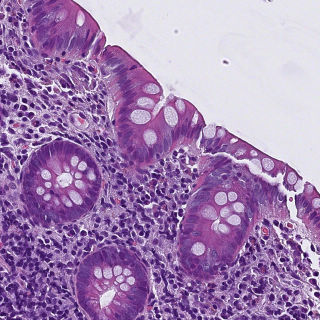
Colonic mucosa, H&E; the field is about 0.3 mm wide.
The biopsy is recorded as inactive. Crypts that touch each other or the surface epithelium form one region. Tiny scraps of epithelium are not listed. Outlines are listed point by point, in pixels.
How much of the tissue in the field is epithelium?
About 40%.
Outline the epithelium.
24,0 30,30 42,49 88,58 99,67 113,96 117,140 128,160 148,165 177,147 196,152 201,181 177,246 187,275 202,281 219,275 264,215 290,216 289,202 319,242 319,192 294,168 223,127 208,124 186,99 165,96 159,82 124,49 108,44 97,22 73,0
69,141 45,145 31,158 22,176 23,202 32,218 47,227 87,214 101,192 98,165 88,152
90,255 76,277 77,298 91,319 135,319 151,289 139,258 115,247 105,247